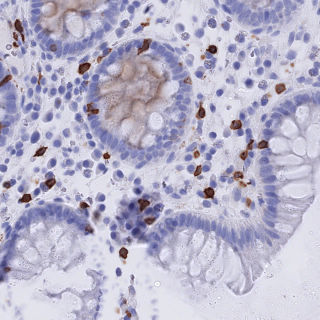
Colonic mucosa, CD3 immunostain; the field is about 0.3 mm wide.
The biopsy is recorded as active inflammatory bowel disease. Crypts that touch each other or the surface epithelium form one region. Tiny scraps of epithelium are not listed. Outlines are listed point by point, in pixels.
Epithelium makes up about 45% of the tissue, in 7 regions, 6 cut by the border.
Epithelium:
(0, 61) (1, 148) (8, 142) (14, 133) (15, 127) (19, 120) (18, 90) (12, 79) (12, 75)
(29, 19) (42, 47) (67, 58) (90, 49) (112, 30) (122, 0) (30, 0)
(149, 38) (127, 42) (105, 59) (92, 76) (86, 98) (94, 134) (137, 168) (170, 158) (193, 112) (187, 66) (170, 47)
(319, 90) (286, 97) (266, 116) (257, 144) (257, 218) (177, 212) (141, 236) (146, 257) (168, 273) (177, 267) (176, 277) (194, 292) (219, 284) (237, 296) (250, 292) (318, 194)
(224, 0) (235, 18) (248, 27) (284, 26) (297, 18) (306, 1)
(79, 210) (56, 202) (24, 212) (3, 246) (0, 283) (34, 276) (46, 262) (60, 266) (68, 256) (70, 267) (79, 265) (85, 257) (81, 242) (93, 234)
(98, 276) (93, 277) (93, 287) (81, 294) (81, 306) (73, 312) (73, 319) (99, 319) (101, 316) (103, 289) (101, 286) (102, 281)